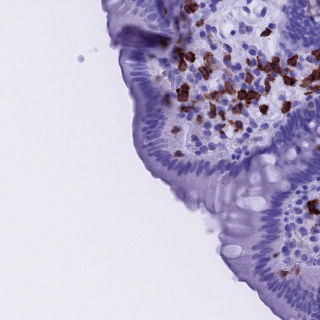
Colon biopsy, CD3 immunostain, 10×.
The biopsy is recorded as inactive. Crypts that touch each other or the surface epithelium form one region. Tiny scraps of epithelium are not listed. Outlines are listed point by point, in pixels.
Epithelium:
101,0 132,100 133,143 149,173 185,205 216,219 223,261 275,315 319,319 319,275 286,269 279,253 286,203 299,187 319,179 319,97 240,161 196,158 182,148 172,96 158,68 179,19 176,4 192,0
290,0 284,9 284,19 279,28 282,40 297,50 318,46 319,0
Epithelium makes up about 50% of the tissue, in 2 regions, 2 cut by the border.